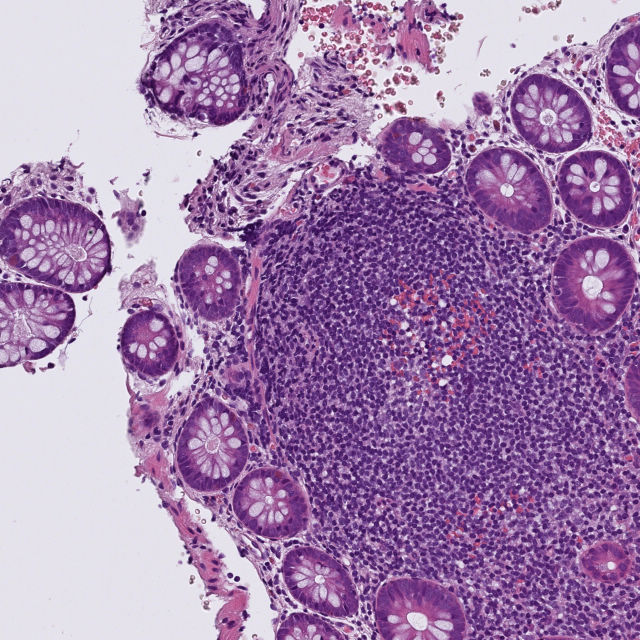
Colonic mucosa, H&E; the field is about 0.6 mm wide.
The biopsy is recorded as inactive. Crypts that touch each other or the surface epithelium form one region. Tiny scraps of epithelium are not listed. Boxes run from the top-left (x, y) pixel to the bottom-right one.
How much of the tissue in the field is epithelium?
About 25%.
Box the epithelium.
(142, 19) to (251, 127)
(381, 118) to (452, 175)
(511, 75) to (593, 154)
(606, 25) to (639, 118)
(0, 197) to (114, 369)
(178, 244) to (242, 322)
(466, 147) to (553, 233)
(552, 237) to (638, 332)
(558, 151) to (633, 228)
(120, 309) to (180, 376)
(626, 356) to (639, 422)
(176, 399) to (250, 493)
(233, 468) to (309, 539)
(276, 613) to (345, 639)
(282, 547) to (359, 618)
(375, 578) to (466, 639)
(582, 542) to (631, 584)